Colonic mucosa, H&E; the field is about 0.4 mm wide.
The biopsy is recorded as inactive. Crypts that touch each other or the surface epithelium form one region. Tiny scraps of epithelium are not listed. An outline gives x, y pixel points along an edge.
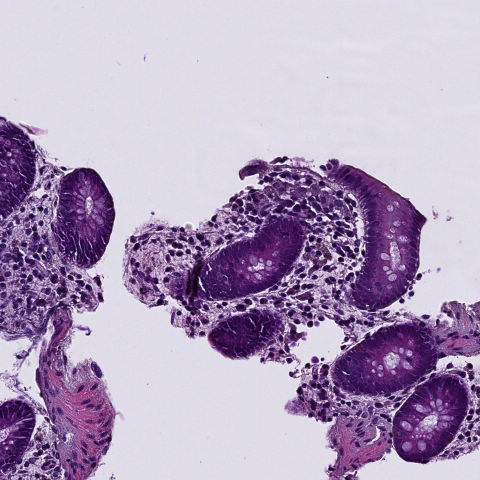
Epithelium makes up about 35% of the tissue, in 8 regions, 2 cut by the border.
Epithelium:
(1, 115) (0, 227) (24, 202) (37, 173) (37, 156) (33, 142) (21, 129) (9, 124)
(81, 167) (61, 181) (52, 238) (63, 260) (85, 270) (101, 259) (112, 235) (116, 210) (100, 176)
(305, 232) (297, 221) (278, 218) (255, 236) (200, 262) (182, 290) (195, 298) (228, 301) (268, 289) (290, 272) (301, 253)
(332, 160) (325, 167) (328, 178) (357, 200) (364, 220) (365, 262) (351, 298) (357, 306) (376, 311) (399, 300) (415, 277) (425, 219) (409, 200) (379, 180)
(281, 319) (268, 310) (233, 316) (213, 330) (210, 342) (229, 358) (246, 358) (260, 352) (273, 341) (282, 327)
(434, 331) (422, 322) (381, 329) (336, 362) (333, 379) (356, 396) (391, 394) (412, 385) (437, 362)
(450, 375) (433, 378) (395, 415) (393, 443) (404, 460) (417, 464) (427, 462) (454, 439) (470, 401) (466, 387)
(18, 399) (0, 405) (0, 474) (14, 470) (30, 445) (37, 421) (32, 407)